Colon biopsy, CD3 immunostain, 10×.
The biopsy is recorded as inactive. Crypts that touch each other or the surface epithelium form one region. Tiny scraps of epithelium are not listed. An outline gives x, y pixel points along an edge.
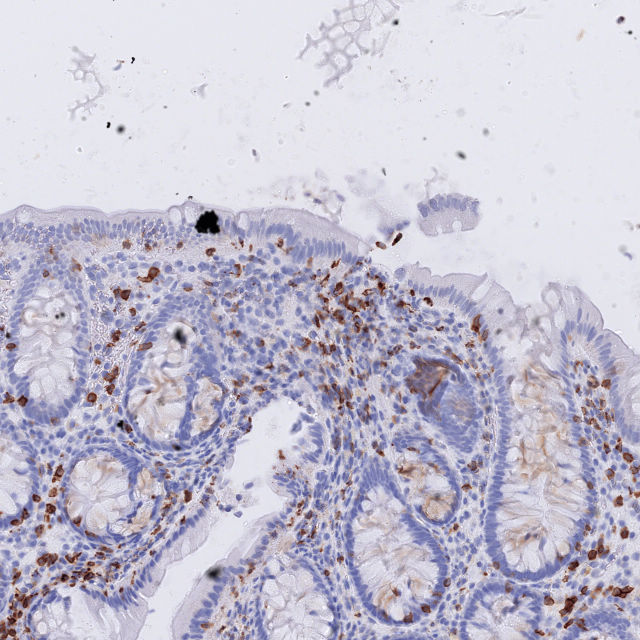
Epithelium:
(411, 221) (378, 204) (379, 240) (340, 225) (342, 207) (333, 212) (326, 198) (317, 205) (328, 217) (283, 205) (234, 211) (191, 198) (164, 210) (109, 213) (91, 206) (43, 209) (21, 204) (0, 214) (0, 260) (24, 264) (10, 306) (3, 362) (16, 400) (28, 418) (49, 427) (61, 424) (80, 402) (95, 343) (84, 262) (98, 250) (119, 246) (162, 257) (210, 245) (263, 244) (298, 266) (362, 272) (373, 263) (369, 253) (401, 242)
(479, 203) (459, 193) (437, 195) (419, 204) (417, 225) (425, 233) (436, 228) (450, 229) (457, 222) (472, 227) (479, 219)
(196, 291) (165, 299) (145, 325) (124, 379) (125, 416) (137, 438) (160, 452) (191, 449) (223, 418) (216, 306)
(394, 271) (395, 280) (466, 323) (492, 378) (496, 448) (483, 527) (491, 565) (521, 583) (553, 578) (580, 553) (601, 515) (574, 353) (582, 350) (597, 366) (611, 420) (631, 446) (639, 446) (639, 353) (604, 327) (600, 310) (575, 285) (551, 281) (535, 307) (516, 304) (487, 273) (440, 275) (418, 261); excluding (500, 341) (502, 336) (505, 335) (510, 341) (514, 340) (516, 337) (520, 340) (527, 338) (533, 344) (524, 353) (521, 360) (518, 361) (515, 358) (509, 359) (503, 355) (505, 347)
(426, 358) (418, 363) (409, 379) (417, 405) (449, 445) (469, 453) (481, 430) (481, 411) (474, 389) (451, 362)
(0, 414) (0, 478) (9, 473) (20, 483) (18, 488) (4, 491) (14, 508) (8, 512) (0, 505) (0, 530) (20, 524) (32, 513) (40, 499) (42, 472) (33, 445) (13, 421)
(111, 444) (76, 452) (57, 488) (64, 523) (98, 544) (122, 543) (143, 531) (166, 497) (153, 465)
(236, 444) (231, 443) (227, 452) (217, 460) (209, 482) (191, 511) (124, 583) (111, 592) (86, 586) (79, 590) (80, 602) (102, 633) (106, 631) (103, 618) (108, 620) (109, 633) (104, 639) (137, 639) (147, 616) (153, 611) (147, 599) (161, 585) (168, 566) (180, 562) (207, 540) (210, 529) (219, 520) (212, 511) (217, 509) (227, 515) (234, 513) (239, 505) (243, 508) (250, 506) (251, 494) (234, 492) (230, 479) (223, 474) (233, 466)
(316, 416) (301, 411) (289, 432) (296, 434) (306, 423) (305, 433) (289, 452) (277, 453) (269, 481) (274, 493) (286, 498) (282, 508) (256, 520) (225, 559) (195, 580) (176, 607) (171, 639) (213, 639) (226, 599) (249, 582) (257, 639) (340, 639) (344, 611) (314, 564) (289, 545) (312, 474) (327, 450) (327, 430)
(411, 427) (393, 439) (398, 472) (376, 456) (363, 473) (344, 524) (346, 564) (357, 596) (372, 616) (391, 626) (410, 625) (430, 615) (449, 583) (447, 555) (414, 513) (443, 526) (462, 501) (457, 472) (428, 436)
(25, 616) (25, 627) (31, 639) (79, 639) (70, 631) (73, 620) (70, 617) (72, 597) (69, 594) (62, 595) (50, 590)
(469, 596) (460, 622) (460, 639) (541, 637) (544, 603) (529, 589) (482, 581)
(636, 639) (627, 619) (608, 609) (579, 618) (558, 639)
Epithelium makes up about 55% of the tissue, in 13 regions, 8 cut by the border.